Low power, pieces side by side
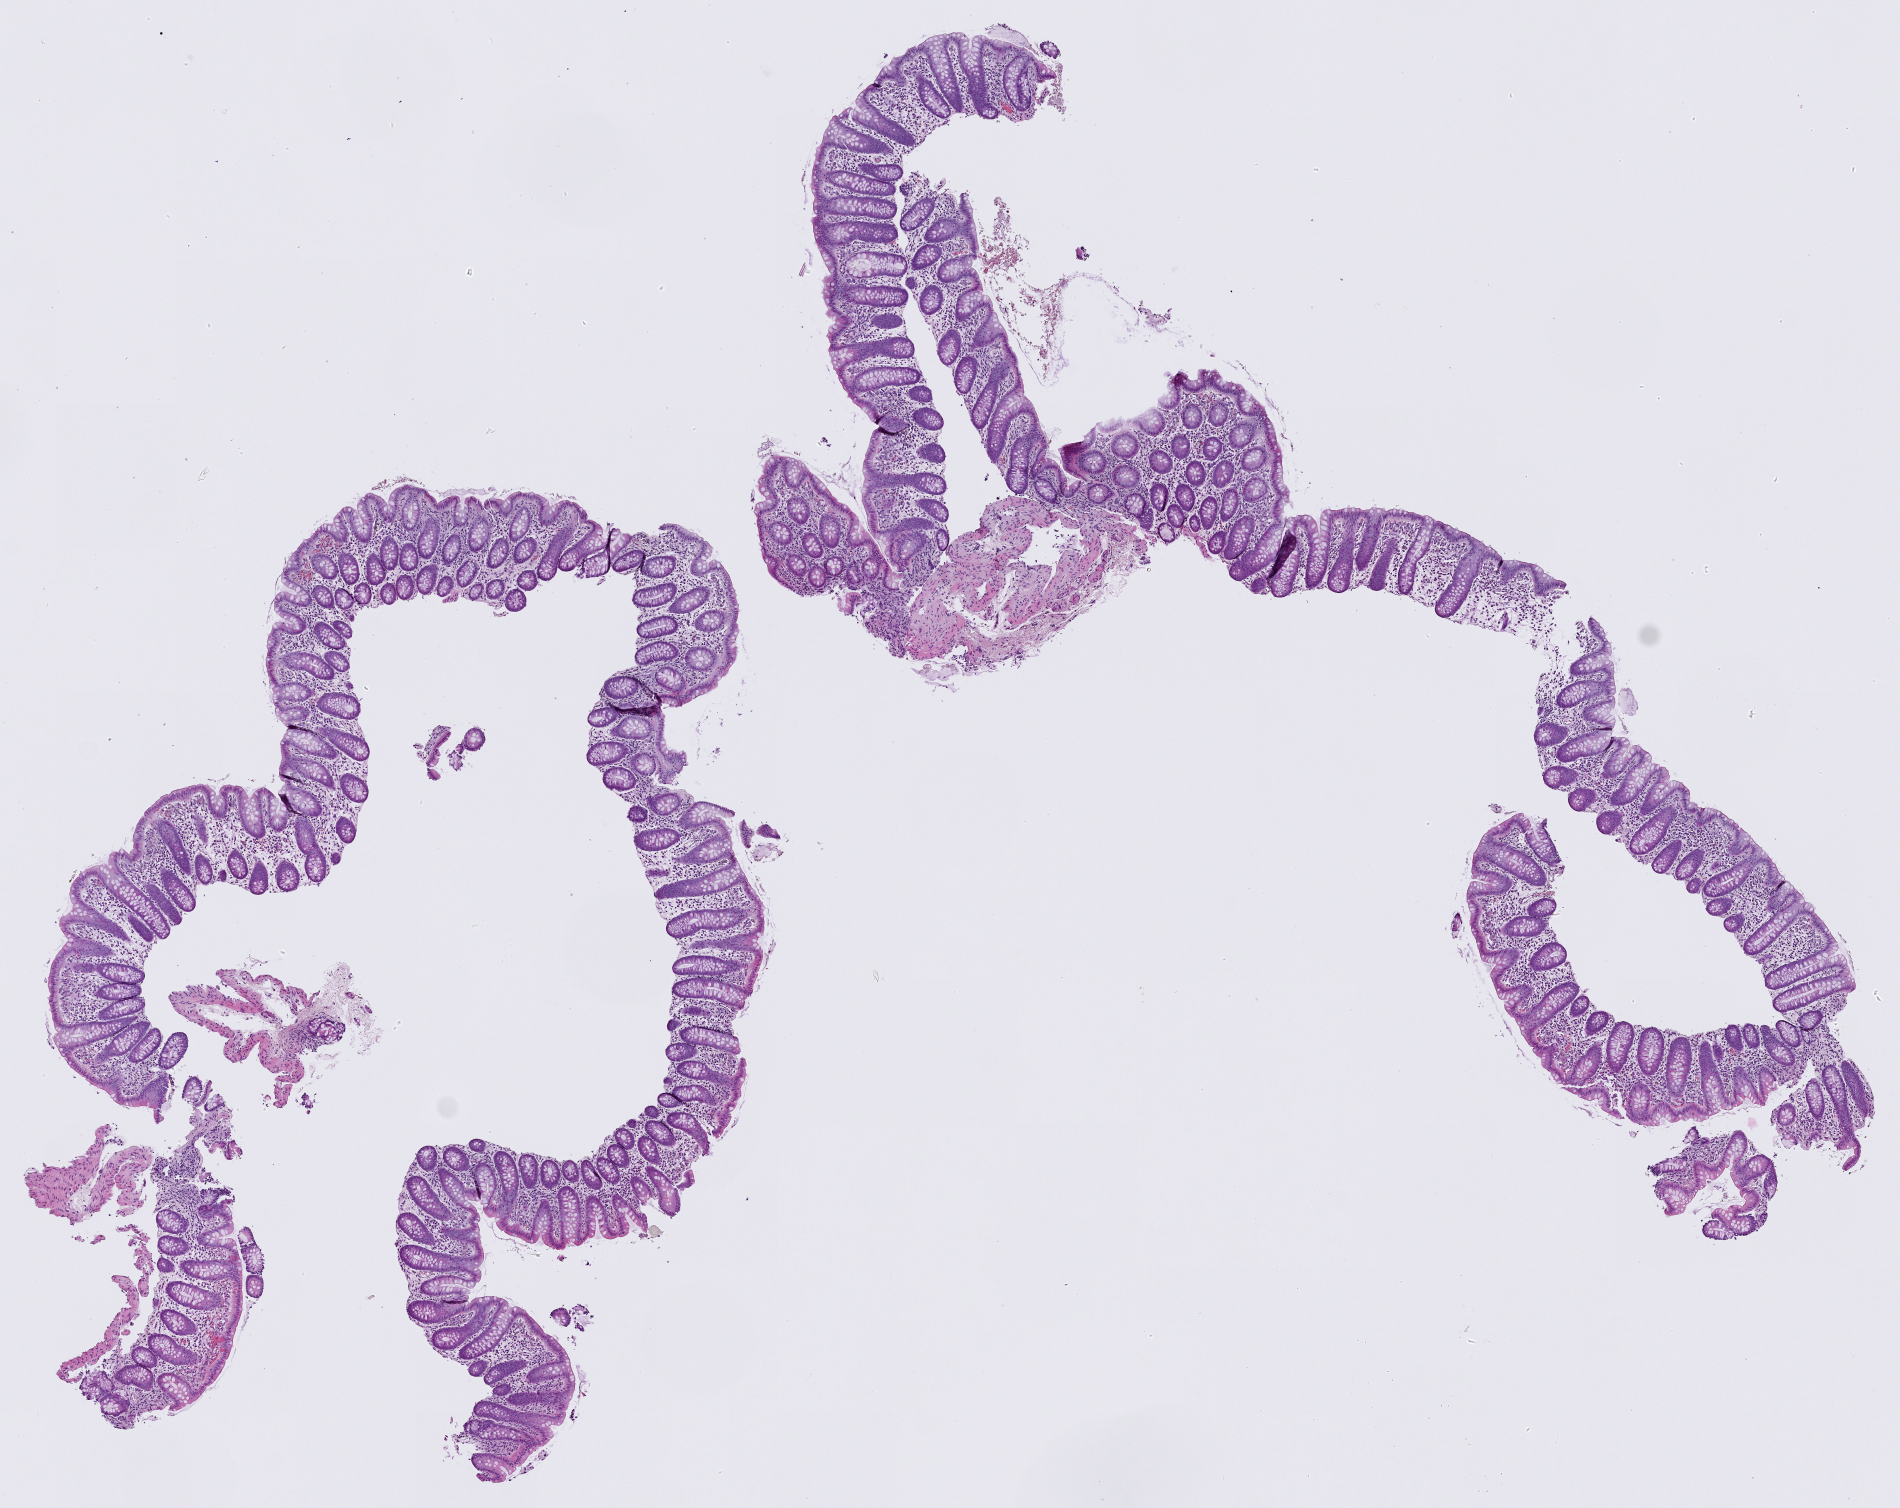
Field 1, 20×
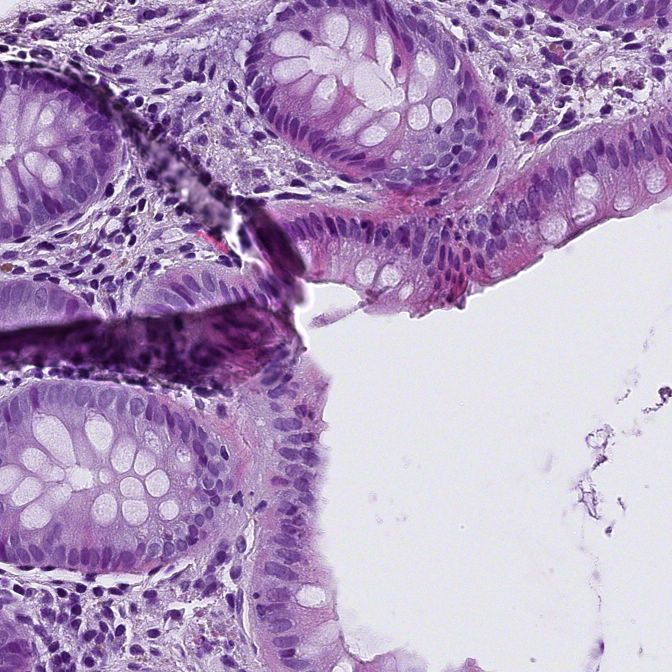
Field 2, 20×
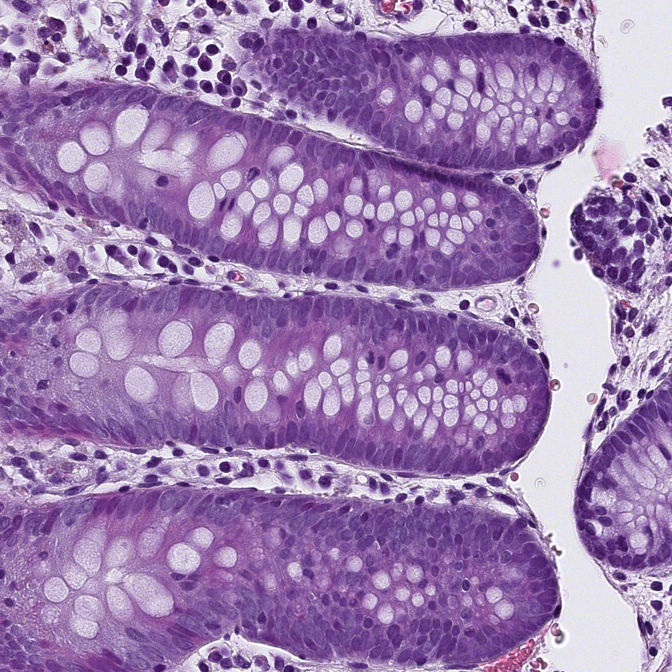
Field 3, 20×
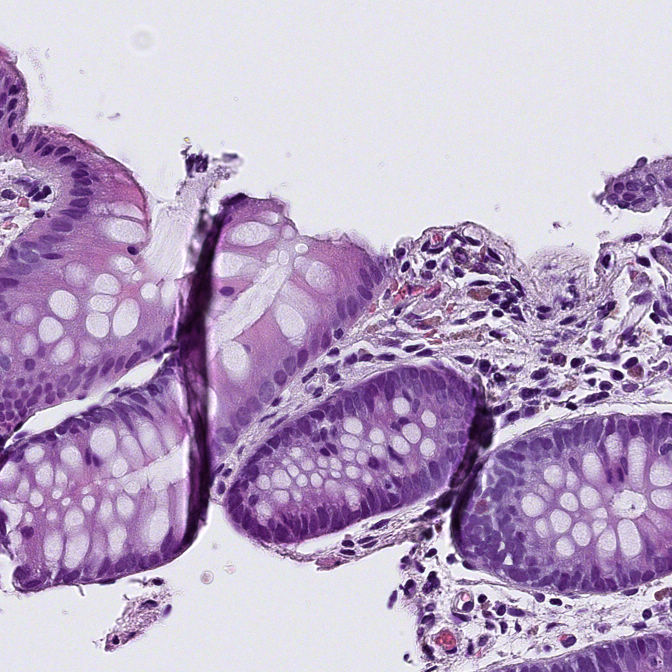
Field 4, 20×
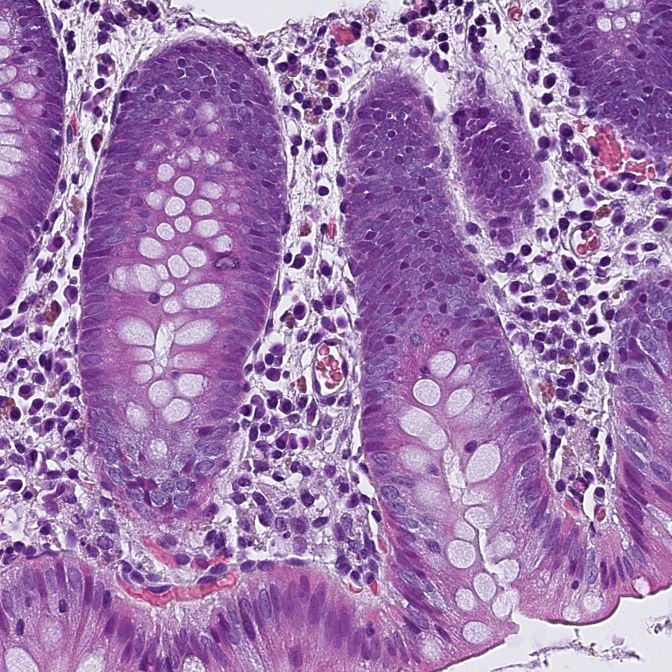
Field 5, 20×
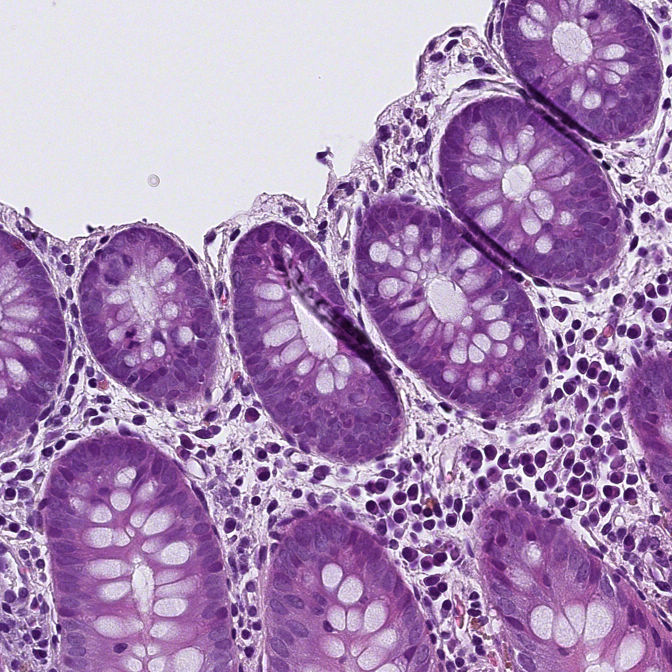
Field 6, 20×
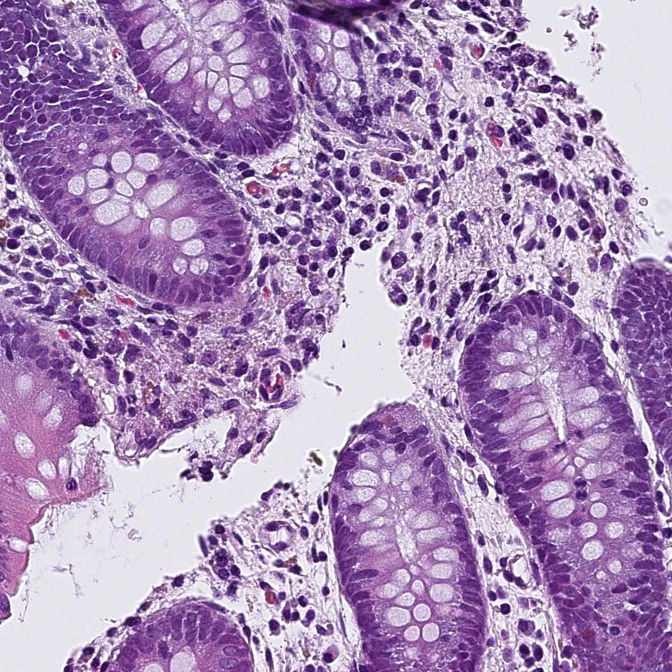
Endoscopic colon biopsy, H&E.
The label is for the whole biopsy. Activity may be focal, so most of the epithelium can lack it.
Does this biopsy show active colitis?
No active colitis: no neutrophils within the epithelium.